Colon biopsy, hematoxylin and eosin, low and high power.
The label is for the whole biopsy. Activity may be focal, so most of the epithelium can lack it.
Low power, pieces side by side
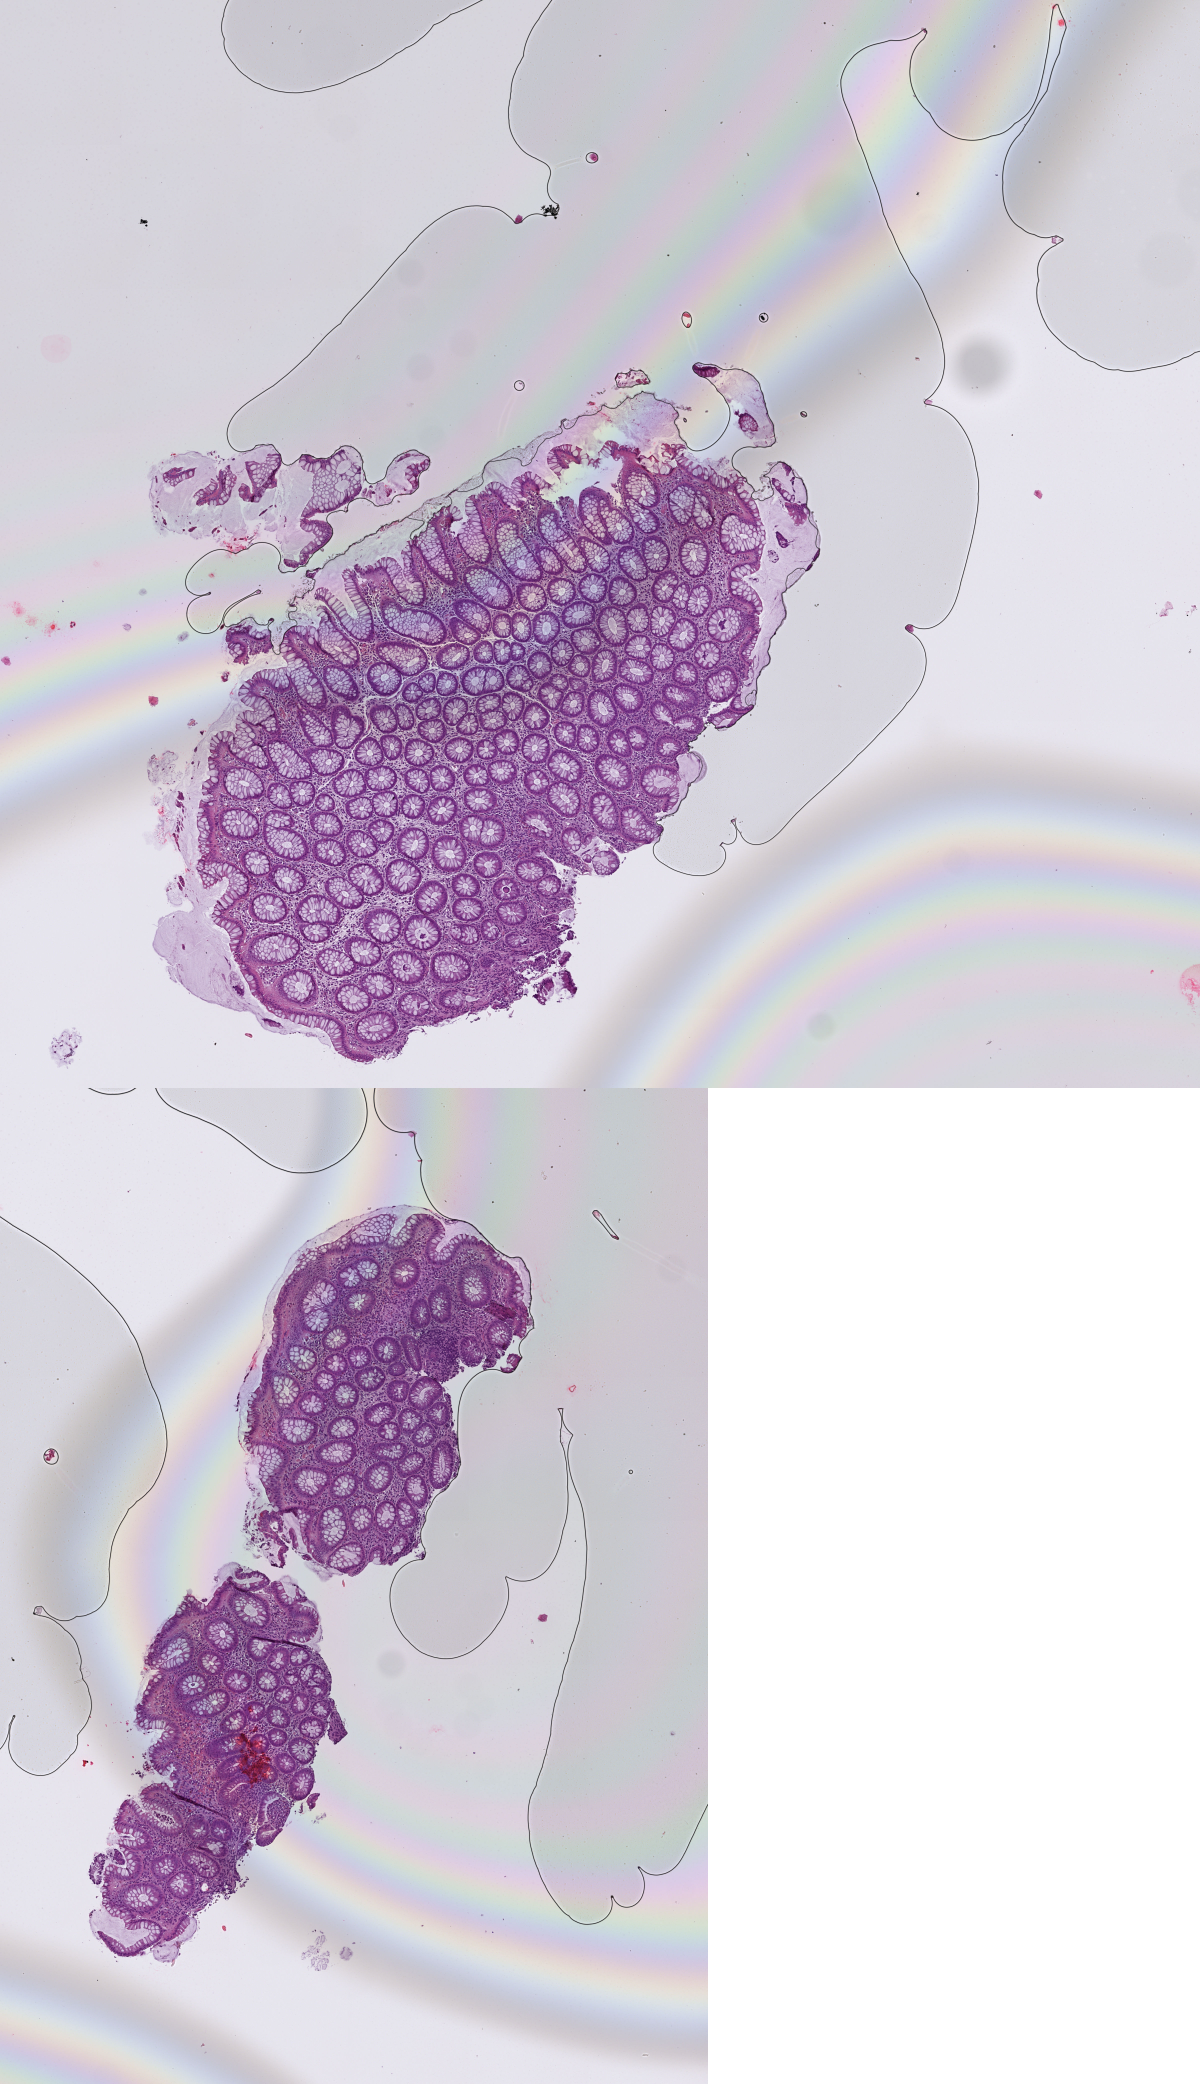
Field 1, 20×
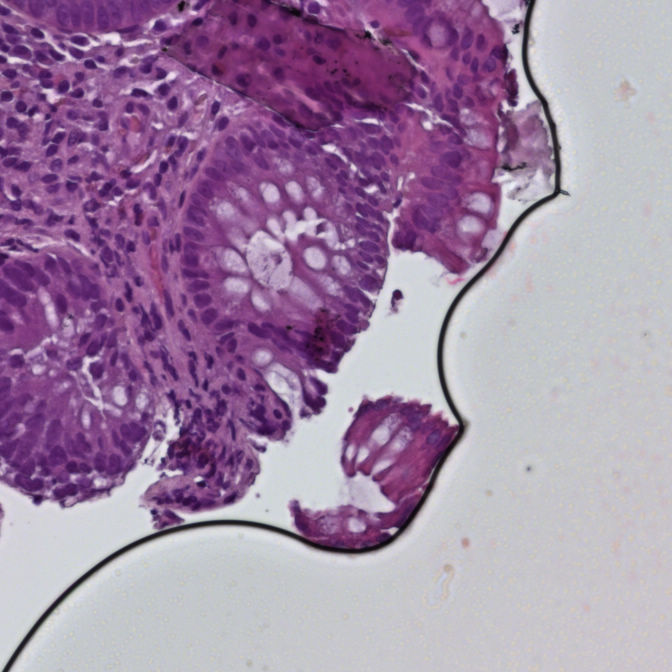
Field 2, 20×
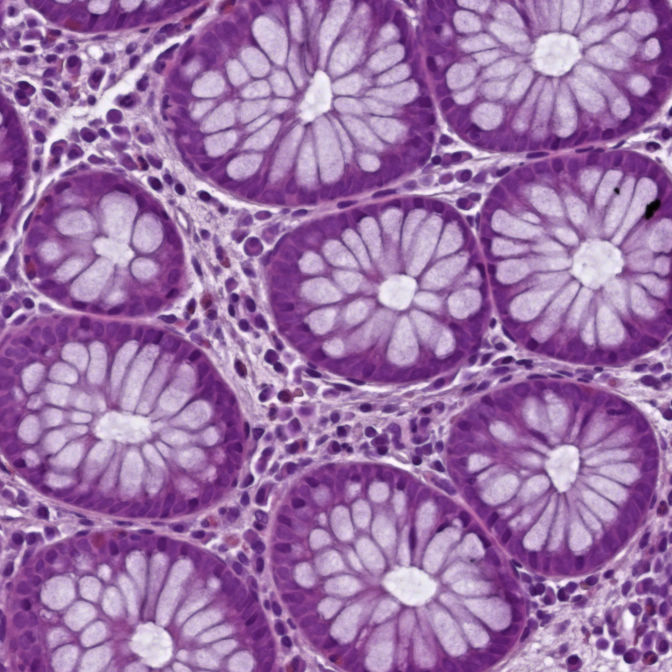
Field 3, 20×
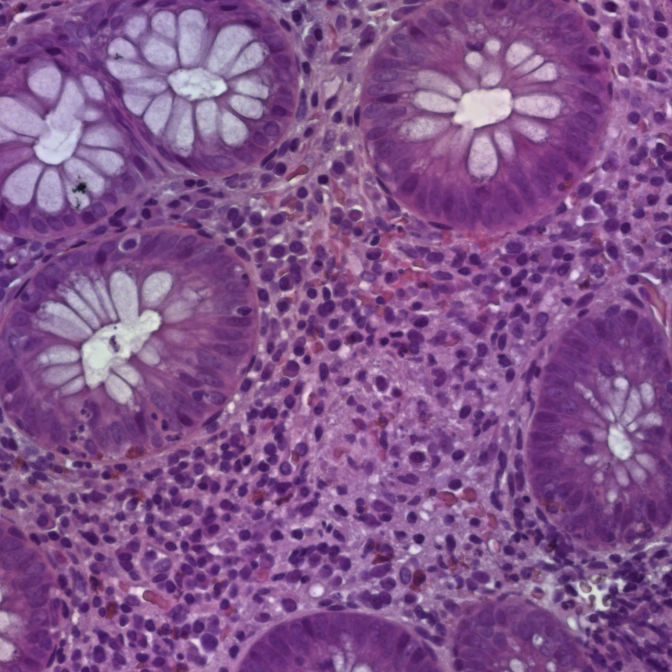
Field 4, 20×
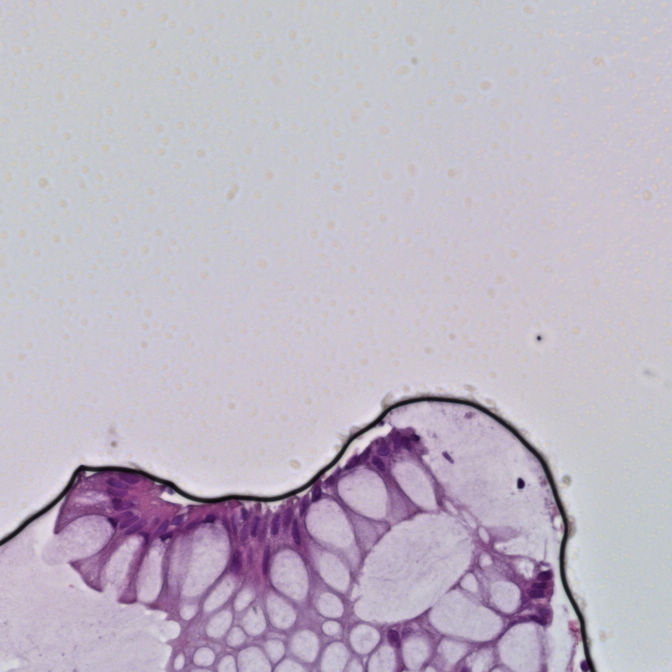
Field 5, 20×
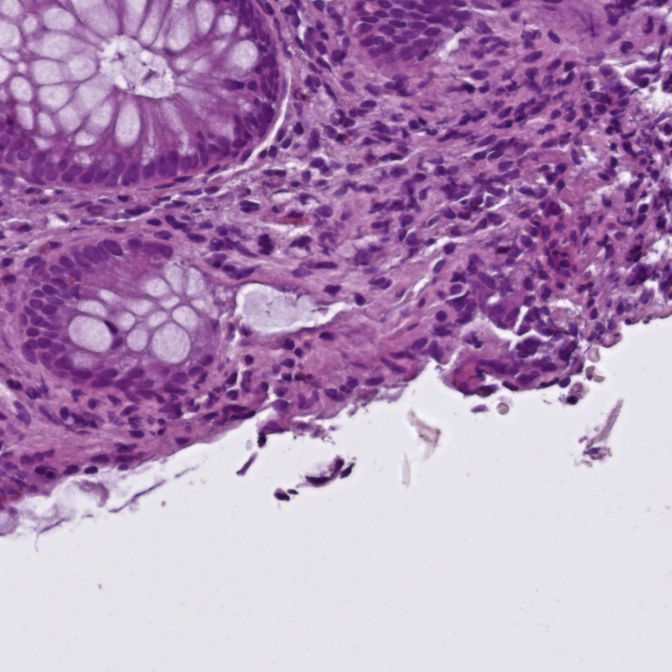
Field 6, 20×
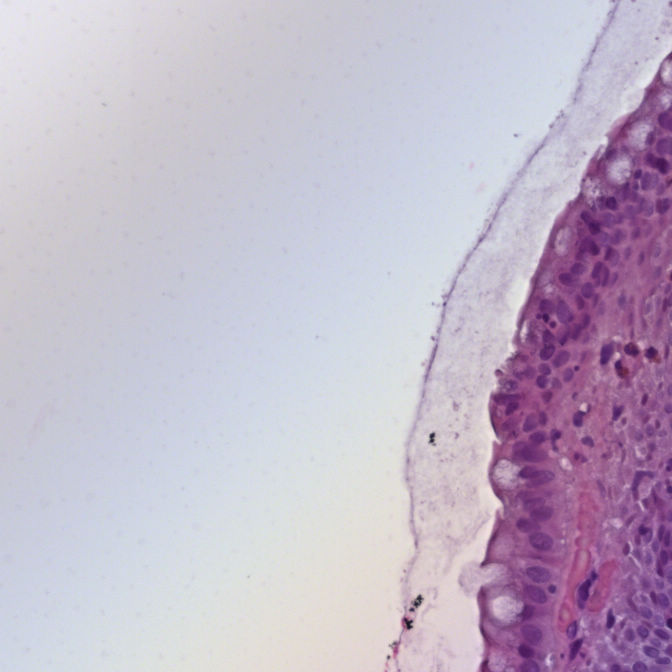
Active colitis: neutrophils are present within the epithelium.